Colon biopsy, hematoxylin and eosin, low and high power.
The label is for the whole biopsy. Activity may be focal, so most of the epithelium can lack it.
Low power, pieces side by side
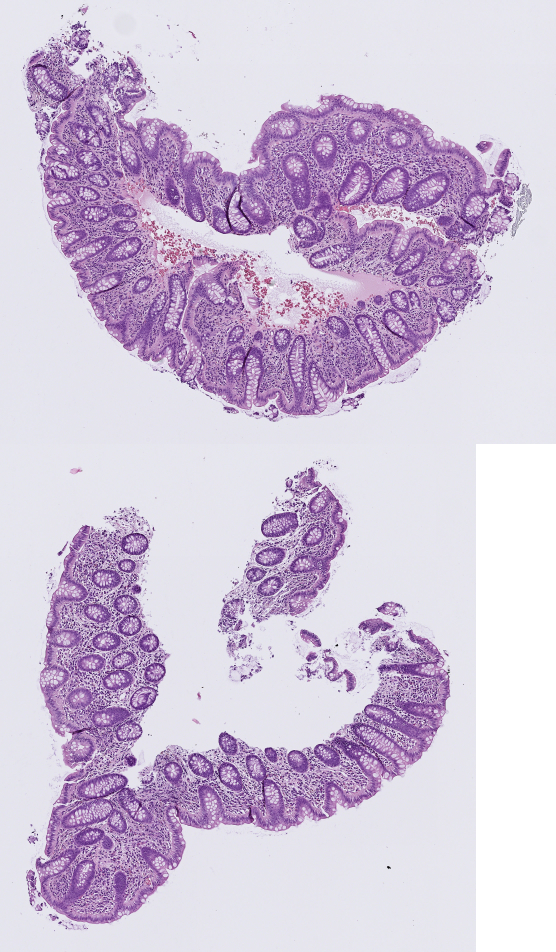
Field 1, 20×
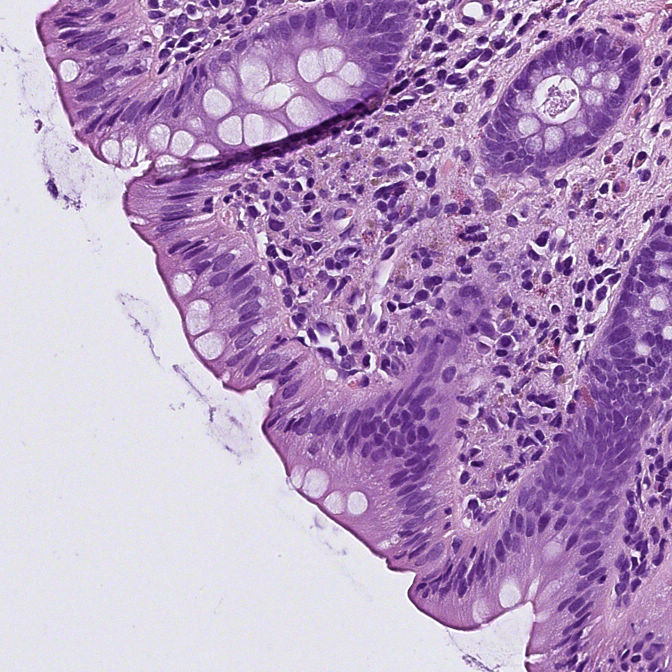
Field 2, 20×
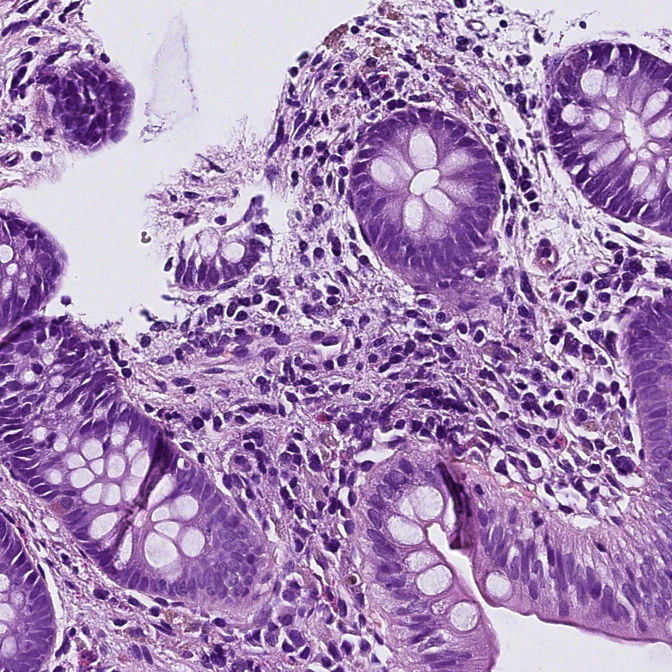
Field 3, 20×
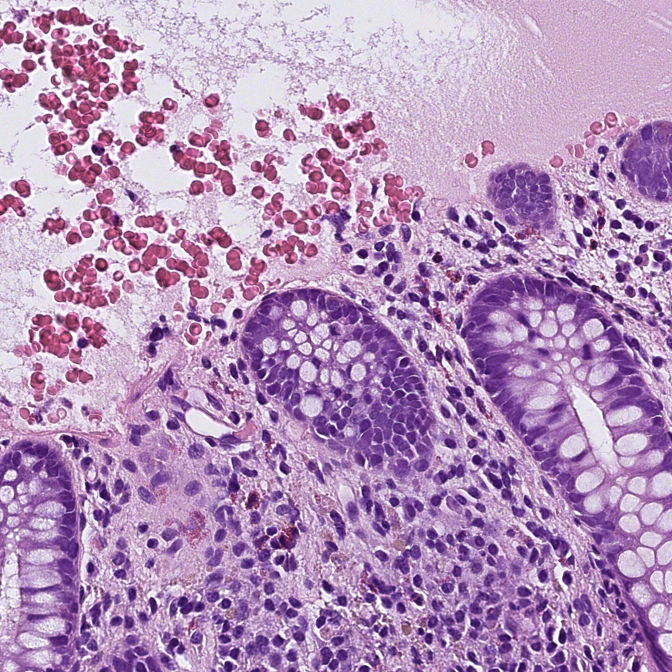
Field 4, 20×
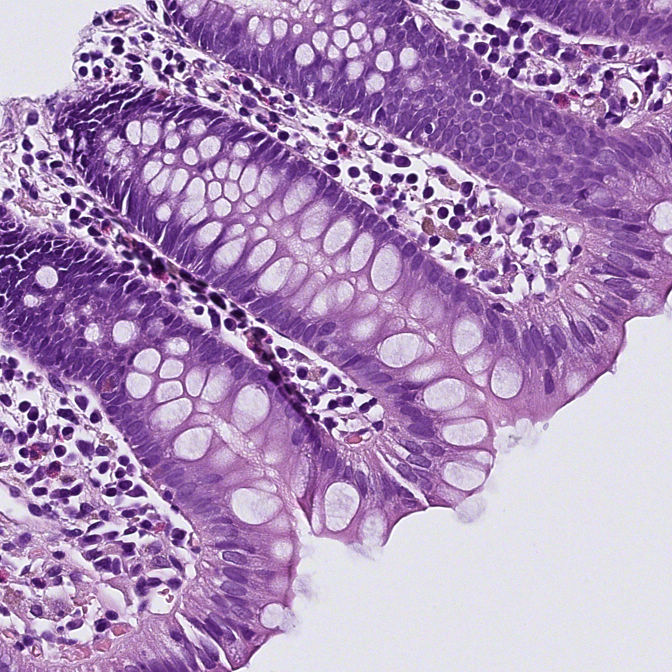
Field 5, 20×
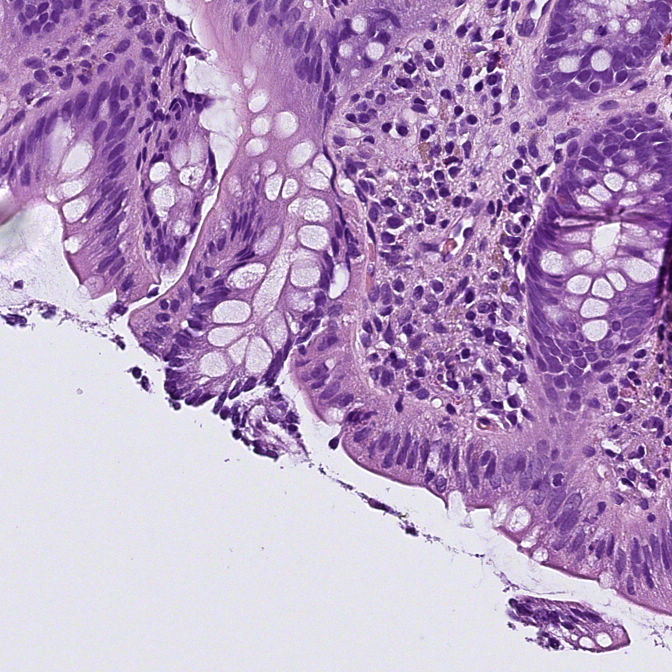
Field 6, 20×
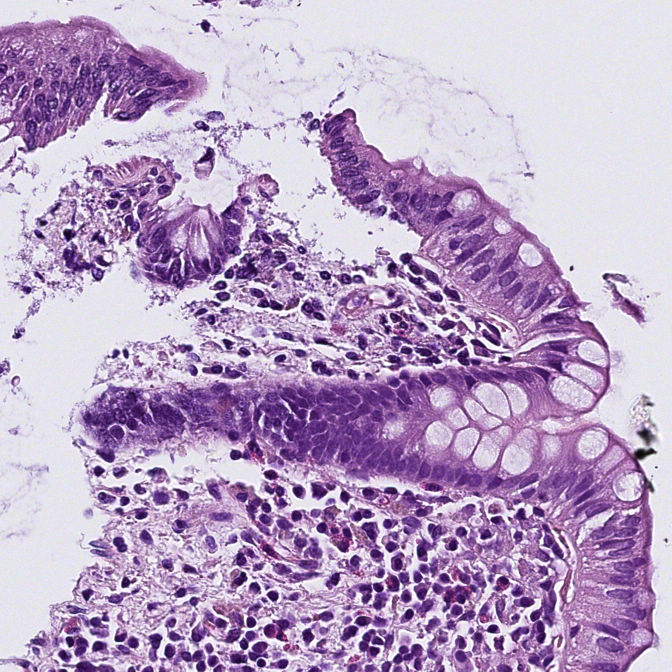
No active colitis: no neutrophils within the epithelium.